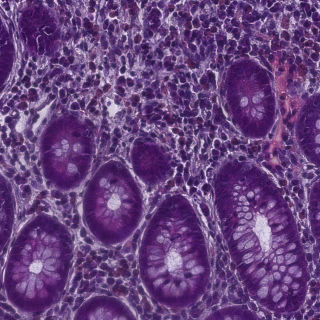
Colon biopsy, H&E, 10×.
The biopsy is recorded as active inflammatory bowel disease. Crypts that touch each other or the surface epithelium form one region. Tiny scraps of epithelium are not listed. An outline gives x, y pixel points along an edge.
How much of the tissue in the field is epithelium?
About 40%.
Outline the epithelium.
(0, 15) (0, 94) (11, 74) (16, 58) (13, 38)
(30, 5) (21, 13) (19, 19) (21, 39) (32, 56) (53, 56) (59, 50) (62, 39) (58, 21) (46, 7)
(75, 115) (63, 115) (47, 126) (40, 144) (41, 164) (46, 178) (65, 190) (77, 187) (84, 180) (95, 150) (94, 133) (87, 123)
(239, 61) (228, 71) (222, 92) (234, 123) (247, 136) (258, 138) (274, 122) (275, 91) (265, 70) (252, 61)
(318, 94) (311, 97) (302, 106) (296, 122) (296, 138) (305, 156) (319, 167)
(1, 175) (0, 175) (0, 255) (10, 239) (16, 217) (16, 202) (11, 186)
(49, 216) (38, 216) (22, 230) (6, 264) (8, 296) (30, 313) (43, 311) (60, 298) (73, 262) (68, 230)
(116, 162) (106, 164) (93, 176) (84, 196) (84, 219) (103, 243) (126, 239) (139, 224) (144, 209) (139, 185)
(140, 139) (133, 147) (131, 162) (136, 174) (153, 186) (163, 182) (169, 176) (172, 169) (171, 160) (161, 147) (146, 139)
(171, 196) (159, 207) (145, 232) (139, 251) (139, 273) (155, 299) (180, 308) (196, 301) (206, 290) (211, 264) (196, 212) (182, 197)
(231, 161) (213, 182) (223, 236) (252, 297) (276, 316) (290, 316) (302, 306) (310, 278) (295, 218) (262, 170)
(319, 181) (315, 184) (309, 196) (309, 221) (319, 251)
(74, 319) (135, 318) (129, 309) (118, 300) (111, 297) (95, 297) (79, 310)
(206, 319) (259, 319) (254, 314) (241, 307) (229, 307) (217, 310)